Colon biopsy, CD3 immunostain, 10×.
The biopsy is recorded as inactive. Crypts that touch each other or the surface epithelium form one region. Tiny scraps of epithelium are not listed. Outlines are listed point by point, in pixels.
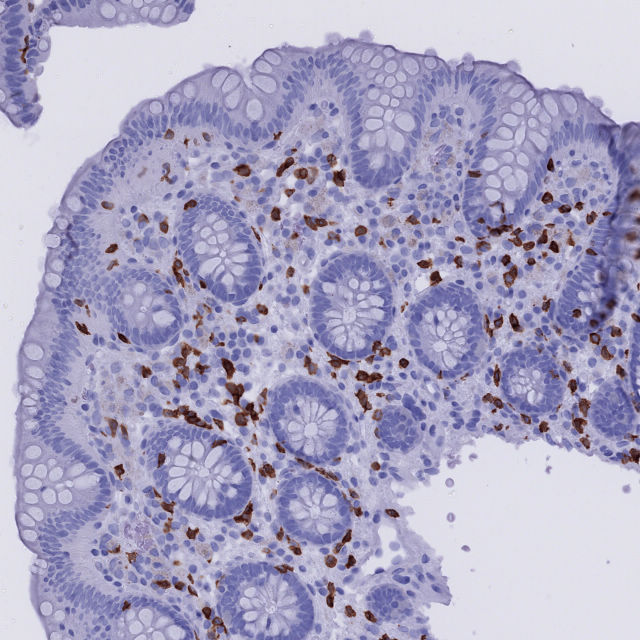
Epithelium:
(0, 113) (18, 130) (39, 122) (44, 108) (38, 78) (51, 55) (53, 28) (168, 29) (188, 22) (197, 0) (46, 0) (37, 9) (32, 0) (0, 0)
(639, 121) (617, 122) (582, 90) (538, 87) (509, 62) (445, 59) (337, 33) (320, 46) (267, 48) (245, 71) (208, 66) (131, 109) (118, 133) (74, 173) (53, 210) (32, 319) (16, 354) (13, 520) (33, 556) (29, 601) (45, 638) (198, 639) (196, 627) (164, 601) (106, 584) (86, 553) (87, 540) (116, 498) (110, 472) (76, 412) (89, 340) (109, 329) (156, 350) (184, 326) (182, 303) (166, 278) (122, 263) (114, 238) (119, 202) (162, 148) (196, 138) (269, 149) (314, 101) (327, 100) (341, 110) (352, 179) (378, 194) (419, 161) (434, 109) (450, 100) (467, 111) (475, 128) (461, 215) (477, 239) (521, 224) (557, 160) (570, 153) (598, 156) (616, 174) (617, 193) (554, 313) (563, 331) (579, 336) (611, 319) (620, 288) (639, 261)
(201, 191) (179, 210) (178, 250) (197, 283) (223, 302) (240, 305) (256, 291) (263, 273) (256, 234) (232, 203) (215, 191)
(362, 251) (344, 253) (321, 269) (309, 294) (310, 327) (327, 353) (346, 362) (362, 361) (377, 352) (396, 318) (396, 288) (388, 269) (377, 257)
(276, 386) (265, 408) (266, 421) (276, 443) (307, 466) (339, 463) (352, 437) (352, 422) (342, 396) (321, 381) (304, 376)
(433, 285) (409, 311) (405, 331) (418, 365) (438, 379) (452, 381) (471, 375) (486, 354) (487, 318) (473, 290) (457, 283)
(517, 348) (507, 355) (500, 368) (499, 391) (503, 399) (528, 415) (545, 416) (554, 412) (567, 394) (558, 360) (542, 346)
(639, 296) (630, 330) (628, 384) (625, 386) (616, 380) (606, 381) (594, 393) (589, 405) (591, 426) (609, 441) (629, 440) (639, 423)
(146, 430) (139, 458) (161, 498) (205, 521) (226, 520) (246, 507) (255, 489) (255, 473) (233, 440) (177, 420) (159, 421)
(289, 477) (280, 485) (275, 501) (276, 517) (286, 533) (312, 547) (341, 541) (354, 522) (354, 508) (346, 493) (317, 471)
(382, 408) (375, 415) (375, 435) (389, 450) (408, 457) (423, 440) (421, 418) (414, 411) (396, 405)
(216, 584) (217, 606) (242, 639) (308, 639) (314, 631) (315, 601) (303, 580) (286, 566) (243, 561) (229, 567)
(373, 588) (363, 600) (363, 615) (369, 622) (376, 625) (400, 625) (412, 615) (412, 599) (406, 590) (394, 583) (385, 583)
Epithelium makes up about 55% of the tissue, in 13 regions, 4 cut by the border.